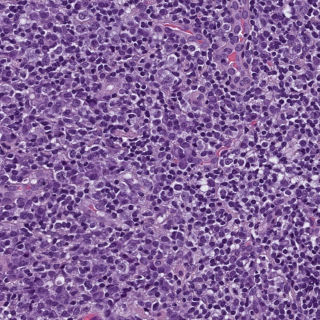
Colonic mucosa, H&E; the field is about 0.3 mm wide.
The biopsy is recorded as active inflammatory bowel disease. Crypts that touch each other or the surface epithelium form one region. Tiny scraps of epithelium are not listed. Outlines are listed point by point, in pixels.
There is no epithelium in this field.